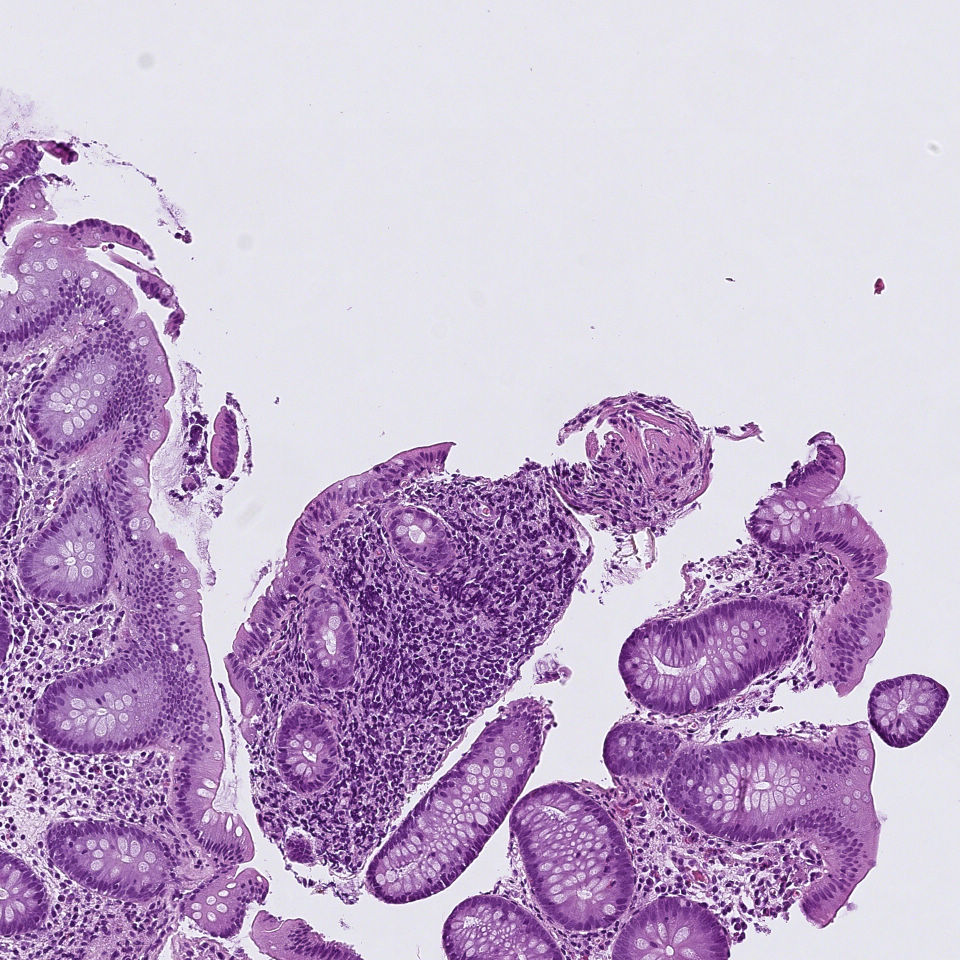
Colon biopsy, H&E, 10×.
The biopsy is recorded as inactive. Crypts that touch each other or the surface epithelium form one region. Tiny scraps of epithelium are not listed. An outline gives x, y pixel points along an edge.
Epithelium makes up about 50% of the tissue, in 18 regions, 7 cut by the border.
Epithelium:
23,140 0,153 0,241 12,226 36,218 3,263 18,288 0,292 0,357 62,340 30,401 26,425 65,469 92,455 108,458 65,493 50,523 25,547 18,574 44,602 88,607 114,591 125,603 113,655 52,684 38,701 35,726 45,741 71,754 161,749 174,756 175,817 214,869 179,912 225,940 240,932 251,903 265,904 269,883 253,868 239,869 255,855 251,833 241,818 215,808 226,749 201,581 150,512 152,460 168,437 172,419 165,405 175,384 154,323 137,311 133,290 89,260 86,249 118,244 150,260 152,251 135,232 102,219 47,224 56,214 34,173 45,153 64,164 77,154 70,143
112,252 110,254 110,257 114,262 124,266 136,274 136,284 148,298 156,299 162,306 172,309 168,316 165,328 170,334 176,335 180,330 180,326 184,321 185,316 173,289 161,278
0,459 0,530 9,521 13,513 14,498 17,489 15,485 16,477 15,474 10,469 9,466
226,406 214,421 210,442 210,465 220,478 230,476 235,470 240,449 236,415
450,444 401,452 369,472 341,480 322,491 296,521 287,539 283,567 239,629 224,660 228,682 239,699 246,739 257,736 266,724 266,699 257,681 258,657 275,638 297,594 315,580 321,565 319,540 355,505 382,497 404,480 442,471
398,509 388,520 388,531 399,555 427,570 440,570 452,558 452,550 440,521 423,509
824,441 813,460 760,503 748,530 760,545 795,557 825,549 847,567 849,589 822,623 817,659 819,682 844,696 861,681 882,645 892,591 879,578 888,555 878,534 852,507 829,504 843,479 846,458 837,444
0,611 0,665 6,658 12,640 9,622
320,590 305,620 304,643 310,665 321,683 337,690 353,678 357,642 343,603 330,592
808,612 791,601 754,597 684,620 655,620 626,640 618,669 632,695 650,710 669,716 705,711 791,661 809,634
299,705 284,719 278,731 276,757 286,782 307,794 321,789 332,778 339,763 339,750 322,714 310,706
636,880 623,834 596,801 565,782 521,794 543,749 541,709 529,697 501,709 366,873 369,891 387,904 435,895 508,818 535,899 567,930 610,926 627,910
949,696 921,674 881,681 870,694 867,722 842,725 818,741 757,734 703,744 626,722 608,733 602,756 614,775 664,777 673,808 715,837 749,845 812,842 826,873 807,890 800,910 819,925 875,866 881,829 871,792 871,731 890,747 908,747 934,725
0,850 0,936 36,929 44,921 51,899 27,863
48,831 47,847 55,864 80,885 110,899 144,904 159,897 178,863 160,837 135,825 63,821
442,931 448,959 564,959 531,913 501,897 477,895 461,902
255,917 256,942 274,959 362,959 346,945 325,940 301,919 279,925 264,910
612,952 612,959 728,959 730,943 716,915 704,905 669,897 653,902 632,919